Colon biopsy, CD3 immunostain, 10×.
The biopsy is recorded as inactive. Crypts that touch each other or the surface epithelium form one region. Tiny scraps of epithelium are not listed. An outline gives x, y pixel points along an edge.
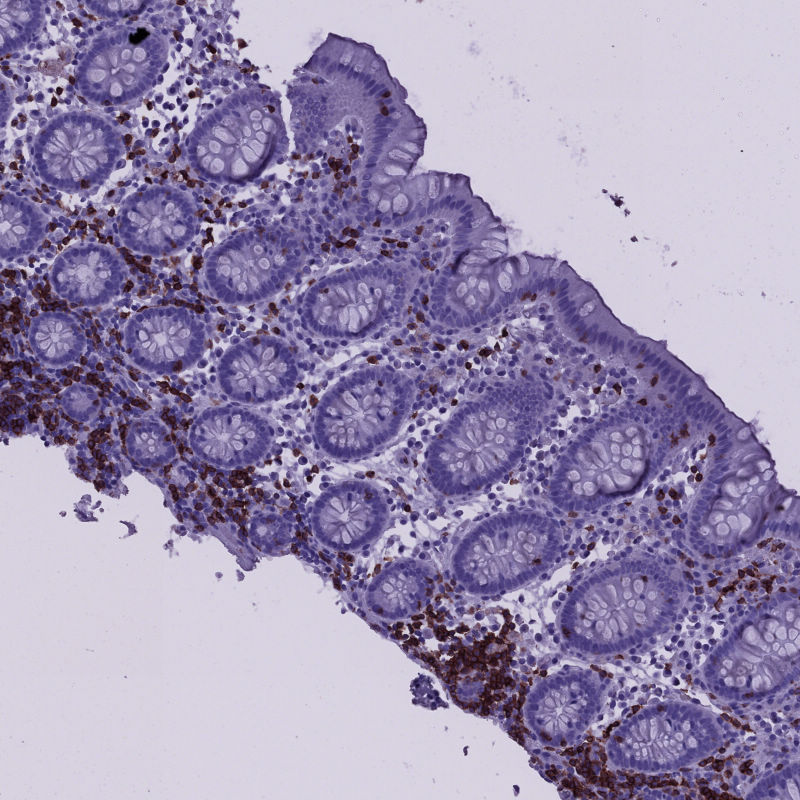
Epithelium makes up about 45% of the tissue, in 29 regions, 7 cut by the border.
Epithelium:
(0, 77) (0, 128) (1, 128) (6, 123) (12, 109) (12, 97) (8, 85)
(42, 0) (0, 0) (0, 57) (23, 48) (40, 31) (44, 21)
(73, 111) (54, 119) (39, 134) (33, 159) (49, 184) (82, 191) (110, 174) (122, 153) (122, 138) (102, 118)
(164, 41) (143, 28) (98, 38) (77, 68) (79, 89) (99, 105) (137, 100) (157, 83) (166, 64)
(92, 12) (100, 17) (106, 19) (125, 19) (139, 15) (149, 6) (159, 1) (164, 0) (83, 0)
(194, 127) (187, 141) (194, 171) (241, 185) (275, 164) (291, 141) (299, 153) (310, 154) (344, 118) (357, 117) (365, 156) (353, 201) (355, 223) (401, 227) (439, 218) (451, 226) (452, 258) (430, 296) (439, 322) (469, 329) (514, 306) (545, 300) (570, 336) (637, 375) (640, 396) (586, 428) (560, 458) (547, 492) (556, 506) (590, 512) (632, 495) (676, 453) (701, 441) (707, 463) (689, 510) (692, 548) (716, 560) (767, 537) (799, 545) (799, 495) (778, 480) (752, 424) (665, 343) (623, 323) (571, 266) (550, 255) (512, 253) (509, 227) (467, 176) (417, 171) (426, 125) (370, 45) (337, 34) (322, 42) (303, 69) (325, 82) (288, 88) (288, 124) (282, 97) (262, 87) (229, 96)
(0, 192) (0, 259) (11, 259) (37, 245) (44, 234) (43, 214) (35, 206)
(103, 246) (72, 247) (53, 265) (50, 277) (55, 290) (74, 305) (104, 304) (120, 289) (125, 276) (123, 267)
(138, 191) (127, 199) (119, 215) (119, 231) (126, 244) (150, 256) (165, 256) (183, 248) (198, 222) (190, 200) (169, 187)
(301, 237) (275, 226) (242, 231) (209, 255) (205, 277) (210, 288) (228, 304) (257, 304) (271, 298) (303, 261)
(43, 312) (34, 319) (28, 333) (32, 351) (50, 365) (63, 365) (77, 359) (85, 344) (79, 325) (63, 312)
(128, 324) (127, 353) (134, 363) (151, 372) (174, 374) (185, 370) (201, 357) (206, 345) (201, 325) (180, 308) (151, 307)
(258, 333) (225, 354) (218, 379) (231, 398) (261, 405) (287, 395) (298, 380) (299, 369) (291, 347)
(410, 270) (400, 264) (369, 264) (327, 276) (308, 291) (303, 317) (324, 337) (363, 338) (404, 307) (412, 285)
(404, 375) (386, 367) (369, 367) (346, 377) (327, 392) (314, 421) (315, 437) (322, 449) (335, 459) (354, 460) (372, 454) (393, 439) (406, 419) (413, 395)
(542, 382) (525, 372) (458, 409) (428, 448) (429, 485) (447, 497) (471, 496) (507, 475) (549, 407)
(75, 384) (62, 394) (61, 402) (69, 416) (85, 422) (97, 413) (100, 402) (93, 390) (83, 385)
(136, 421) (124, 437) (125, 450) (130, 459) (149, 469) (157, 469) (168, 463) (176, 454) (176, 448) (166, 429) (154, 421)
(194, 422) (189, 437) (192, 449) (208, 463) (224, 468) (259, 463) (272, 441) (270, 423) (240, 408) (211, 408)
(372, 484) (347, 480) (334, 484) (317, 499) (311, 525) (324, 545) (336, 551) (354, 551) (381, 536) (388, 507) (383, 493)
(554, 523) (538, 512) (517, 510) (482, 522) (453, 555) (456, 578) (479, 595) (506, 593) (548, 571) (560, 552) (561, 536)
(260, 512) (251, 520) (248, 527) (248, 538) (259, 552) (265, 555) (277, 555) (289, 543) (291, 526) (280, 515)
(423, 564) (402, 559) (386, 566) (368, 586) (365, 602) (369, 610) (389, 620) (402, 619) (421, 610) (433, 590) (430, 571)
(677, 569) (666, 558) (642, 554) (593, 573) (568, 595) (559, 616) (562, 635) (574, 648) (604, 656) (664, 633) (683, 606)
(799, 579) (753, 607) (710, 655) (703, 675) (716, 695) (758, 701) (799, 680)
(469, 670) (458, 677) (455, 689) (463, 700) (474, 702) (481, 699) (485, 694) (487, 683) (483, 675) (479, 672)
(588, 673) (574, 670) (542, 681) (530, 695) (526, 719) (544, 744) (563, 746) (572, 742) (599, 711) (603, 690)
(720, 731) (707, 709) (678, 701) (662, 702) (626, 719) (610, 737) (608, 752) (613, 763) (622, 768) (673, 771) (714, 750) (721, 738)
(799, 762) (765, 775) (752, 788) (746, 799) (799, 799)